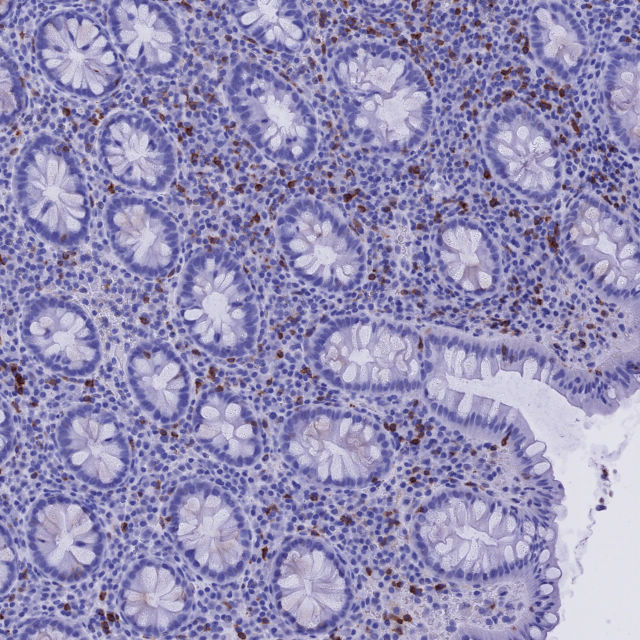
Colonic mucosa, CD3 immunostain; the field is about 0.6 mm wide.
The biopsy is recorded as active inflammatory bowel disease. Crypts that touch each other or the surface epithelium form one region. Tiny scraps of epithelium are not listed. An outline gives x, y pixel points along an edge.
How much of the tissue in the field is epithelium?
About 45%.
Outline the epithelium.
0,43 0,126 6,126 24,109 26,91 19,65
177,21 150,0 115,0 108,10 111,41 89,15 63,11 38,27 35,54 56,87 97,100 121,85 124,59 147,74 172,69 184,51
106,121 99,138 103,172 135,190 160,192 176,172 176,151 166,134 138,113 120,113
226,0 240,28 264,47 292,54 306,43 306,20 297,0
240,63 231,72 227,98 242,129 269,157 291,163 305,161 315,151 318,139 316,117 309,105 253,60
356,41 330,69 350,131 374,153 405,154 432,128 430,85 404,54 377,41
351,0 375,13 387,13 398,2 398,0
505,107 486,126 485,154 509,187 534,203 549,202 558,195 563,179 558,141 529,108
541,3 527,16 534,53 557,77 571,82 589,62 590,43 572,11 559,3
620,51 610,57 603,73 607,119 621,144 639,154 639,53
41,135 27,146 16,167 17,206 38,235 68,247 87,234 91,218 88,188 69,146
112,201 105,221 119,260 141,276 167,275 180,254 180,236 172,218 146,198 122,196
211,247 187,265 177,305 197,345 216,357 240,357 255,346 255,295 234,258
297,201 277,224 279,243 294,274 328,292 353,290 367,269 363,244 320,202
594,197 582,196 566,214 563,246 599,294 629,310 633,348 611,356 597,369 575,368 569,359 559,359 529,341 477,340 366,315 330,323 309,350 315,370 332,386 355,394 419,396 444,421 504,447 524,481 524,508 460,488 435,495 415,514 412,539 432,572 460,585 515,582 525,588 527,608 513,627 465,629 455,639 547,639 557,627 563,580 558,522 566,515 566,492 554,474 546,445 520,411 490,397 469,394 452,381 477,382 486,371 491,377 526,375 579,410 600,415 613,413 639,392 639,237 625,219
444,223 437,231 434,257 442,276 466,295 480,297 494,292 502,278 502,264 491,236 480,225 465,218
34,301 22,323 23,341 34,357 50,370 67,376 93,372 102,358 102,345 86,311 56,296
146,341 128,357 128,382 141,407 154,419 170,423 186,411 191,376 184,361 167,344
0,396 0,464 12,453 15,445 12,412
49,495 40,499 29,514 28,546 44,573 55,580 74,583 98,568 105,549 105,530 91,507 65,495
75,407 58,428 60,453 68,469 79,479 96,488 110,490 121,484 130,471 130,446 123,427 113,414 100,407
187,483 179,488 168,508 169,530 177,548 208,579 222,582 235,578 251,555 251,530 244,509 226,491 205,481
210,388 196,405 193,425 197,438 211,455 226,464 253,465 262,450 254,410 241,396 220,387
285,425 281,452 291,469 308,482 364,488 376,484 392,468 390,441 366,416 316,407 295,413
0,522 0,597 10,589 16,579 18,552 9,530
19,639 89,639 77,627 63,622 59,619 49,617 40,617 32,621 30,625 20,635
142,559 123,579 118,604 133,629 148,637 164,637 192,615 194,590 170,564
299,538 282,548 274,562 273,598 280,614 299,632 325,633 348,615 354,586 331,548